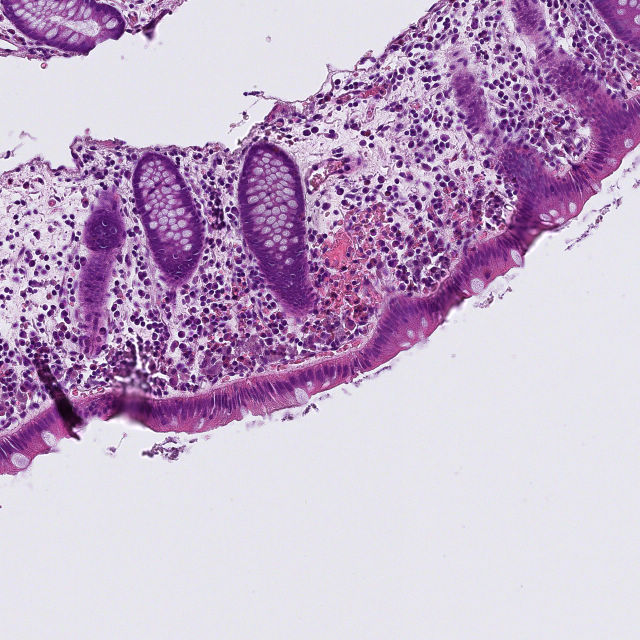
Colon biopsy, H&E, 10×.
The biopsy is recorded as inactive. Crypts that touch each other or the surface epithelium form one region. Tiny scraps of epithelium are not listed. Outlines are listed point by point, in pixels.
Epithelium makes up about 30% of the tissue, in 7 regions, 3 cut by the border.
Epithelium:
639,93 628,100 611,97 556,46 538,0 510,0 516,29 534,47 548,82 589,126 590,149 580,161 558,173 527,145 507,146 499,156 498,170 514,187 517,201 504,231 468,247 433,294 393,298 363,347 297,370 256,376 195,396 155,399 138,391 109,392 55,403 0,437 0,475 23,472 37,456 51,452 58,441 73,437 94,419 122,418 159,433 198,434 248,414 262,416 298,407 408,351 444,323 452,309 511,269 523,266 525,255 543,233 557,231 581,213 601,189 602,181 639,145
0,0 7,18 29,39 74,55 117,41 126,29 119,10 97,0
461,71 452,82 461,119 471,132 479,134 489,123 488,105 484,91 475,77 467,71
590,0 617,38 639,52 639,0
113,193 99,200 84,230 86,261 78,285 78,339 84,353 92,358 101,353 108,339 108,291 115,257 126,234 121,206
147,152 136,162 132,177 136,211 163,280 176,287 197,267 205,226 177,164 163,154
263,141 252,147 242,167 237,190 242,234 282,307 302,317 315,301 309,278 303,181 292,157